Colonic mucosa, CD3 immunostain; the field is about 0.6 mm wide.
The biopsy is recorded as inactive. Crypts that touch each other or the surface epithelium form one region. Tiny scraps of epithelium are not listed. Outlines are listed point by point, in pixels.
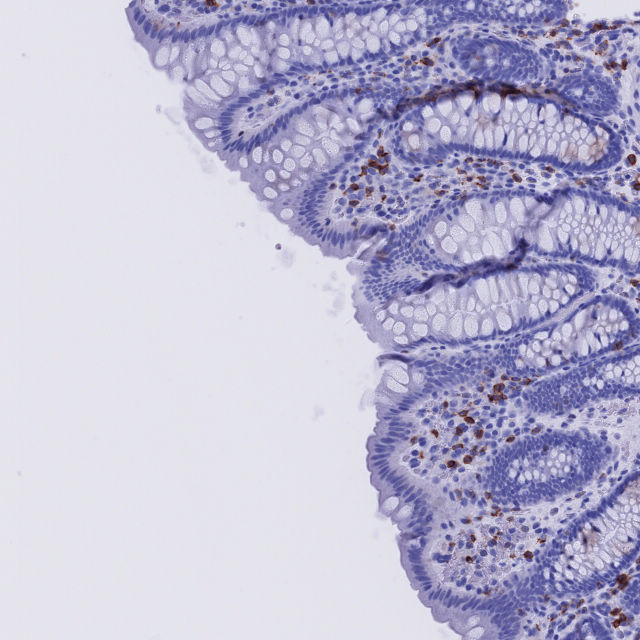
Epithelium:
(132, 0) (126, 18) (152, 66) (170, 78) (182, 67) (183, 81) (208, 101) (184, 98) (192, 132) (278, 221) (327, 257) (352, 260) (360, 284) (355, 316) (384, 351) (379, 365) (407, 365) (407, 384) (385, 373) (376, 390) (365, 459) (378, 508) (399, 531) (400, 562) (434, 619) (461, 639) (520, 639) (529, 613) (592, 594) (639, 553) (639, 470) (531, 568) (487, 596) (456, 590) (431, 555) (445, 500) (401, 457) (426, 400) (503, 373) (534, 378) (582, 365) (527, 391) (525, 405) (538, 415) (639, 397) (639, 346) (620, 350) (639, 336) (633, 307) (609, 295) (578, 304) (596, 289) (592, 270) (525, 261) (569, 258) (637, 276) (639, 205) (573, 187) (462, 193) (402, 225) (336, 222) (331, 214) (338, 176) (394, 119) (391, 148) (413, 166) (469, 154) (580, 174) (612, 168) (624, 143) (603, 121) (620, 104) (610, 79) (574, 75) (556, 100) (518, 86) (542, 78) (538, 56) (487, 37) (455, 49) (473, 79) (423, 97) (389, 84) (333, 89) (265, 127) (240, 128) (250, 104) (291, 79) (387, 61) (460, 24) (551, 25) (567, 14) (566, 0) (361, 0) (377, 3) (301, 5) (188, 25); excluding (541, 279) (539, 282) (539, 292) (537, 294) (529, 294) (527, 299) (517, 306) (518, 313) (516, 318) (510, 311) (505, 310) (497, 303) (492, 302) (486, 306) (480, 300) (476, 300) (474, 310) (478, 316) (478, 331) (472, 337) (465, 333) (459, 337) (453, 337) (449, 333) (451, 327) (449, 314) (439, 310) (430, 316) (426, 310) (433, 295) (438, 291) (446, 291) (449, 288) (456, 290) (456, 297) (458, 299) (475, 298) (477, 296) (475, 286) (479, 279) (486, 280) (490, 277) (497, 281) (504, 279) (511, 295) (520, 298) (523, 296) (519, 279) (520, 274) (527, 275) (531, 279) (537, 274); excluding (467, 202) (480, 202) (484, 225) (498, 226) (510, 233) (512, 249) (506, 251) (502, 258) (486, 256) (467, 264) (462, 259) (461, 251) (450, 254) (442, 248) (441, 243) (450, 234) (450, 229) (466, 213); excluding (240, 27) (248, 30) (253, 29) (260, 42) (259, 54) (254, 58) (254, 64) (251, 66) (246, 65) (241, 60) (232, 59) (228, 55) (231, 49) (241, 43) (237, 34) (237, 29)
(613, 449) (588, 431) (528, 436) (504, 446) (475, 479) (492, 503) (522, 508) (552, 503) (589, 484) (611, 461)
(562, 639) (614, 639) (604, 624) (592, 617) (582, 619)
(639, 575) (625, 588) (619, 600) (621, 608) (632, 614) (639, 614)
Epithelium makes up about 65% of the tissue, in 4 regions, 3 cut by the border.